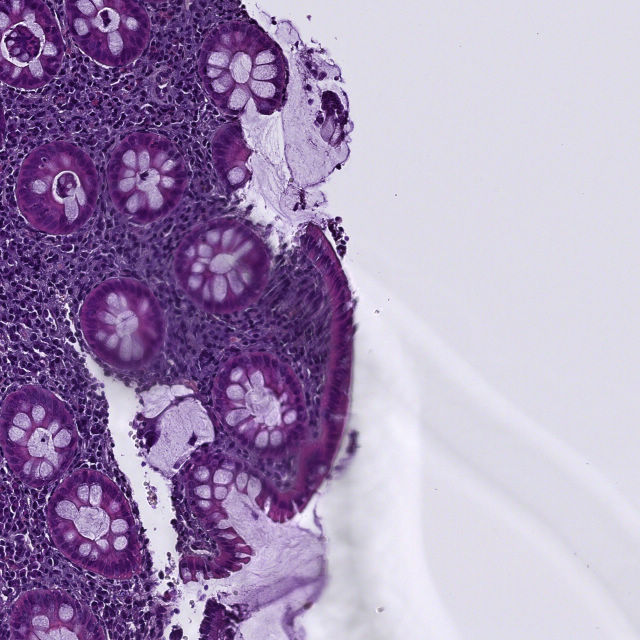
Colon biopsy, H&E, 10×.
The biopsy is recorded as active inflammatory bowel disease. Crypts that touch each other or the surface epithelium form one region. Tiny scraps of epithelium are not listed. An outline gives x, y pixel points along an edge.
Epithelium:
(0, 0) (0, 80) (26, 89) (48, 83) (64, 56) (57, 22) (39, 0)
(66, 0) (68, 31) (96, 60) (124, 65) (146, 45) (151, 26) (137, 0)
(222, 25) (211, 33) (200, 53) (200, 76) (221, 110) (238, 118) (250, 106) (263, 116) (280, 110) (287, 92) (289, 66) (279, 45) (256, 23) (241, 20)
(239, 121) (224, 127) (212, 143) (214, 167) (230, 194) (239, 193) (252, 178) (251, 149)
(327, 90) (320, 97) (321, 105) (314, 113) (312, 123) (319, 131) (322, 140) (339, 151) (348, 143) (348, 136) (353, 126) (349, 112) (336, 92)
(53, 142) (28, 158) (18, 179) (17, 194) (22, 211) (36, 227) (66, 234) (79, 229) (90, 218) (100, 181) (93, 162) (82, 150)
(138, 133) (118, 147) (109, 162) (107, 175) (110, 193) (120, 212) (146, 223) (163, 217) (176, 206) (189, 173) (183, 156) (168, 140)
(233, 218) (197, 227) (179, 246) (174, 260) (185, 293) (215, 313) (233, 312) (254, 301) (270, 268) (271, 254) (263, 239)
(315, 225) (302, 228) (294, 238) (327, 289) (332, 343) (322, 417) (315, 420) (307, 415) (296, 374) (271, 355) (243, 355) (225, 367) (214, 391) (214, 411) (224, 432) (258, 456) (297, 457) (297, 476) (281, 490) (236, 457) (211, 452) (192, 460) (183, 479) (184, 495) (217, 551) (188, 556) (179, 563) (178, 576) (186, 584) (227, 578) (250, 561) (251, 547) (231, 523) (231, 495) (239, 498) (243, 509) (257, 510) (276, 522) (290, 520) (303, 512) (330, 476) (341, 447) (353, 393) (356, 305) (335, 249)
(110, 280) (86, 302) (82, 312) (84, 335) (103, 359) (120, 370) (135, 371) (151, 364) (161, 347) (166, 329) (163, 314) (144, 285) (127, 279)
(27, 386) (6, 402) (0, 439) (11, 470) (27, 485) (40, 488) (59, 479) (73, 463) (79, 437) (55, 396)
(75, 473) (47, 507) (56, 544) (74, 562) (106, 577) (119, 579) (134, 573) (140, 566) (141, 546) (129, 504) (102, 474) (89, 470)
(11, 611) (11, 639) (45, 639) (60, 632) (76, 639) (107, 639) (87, 608) (58, 591) (28, 593)
(211, 599) (207, 603) (203, 614) (200, 639) (235, 639) (235, 614) (223, 604)
Epithelium makes up about 40% of the tissue, in 14 regions, 5 cut by the border.